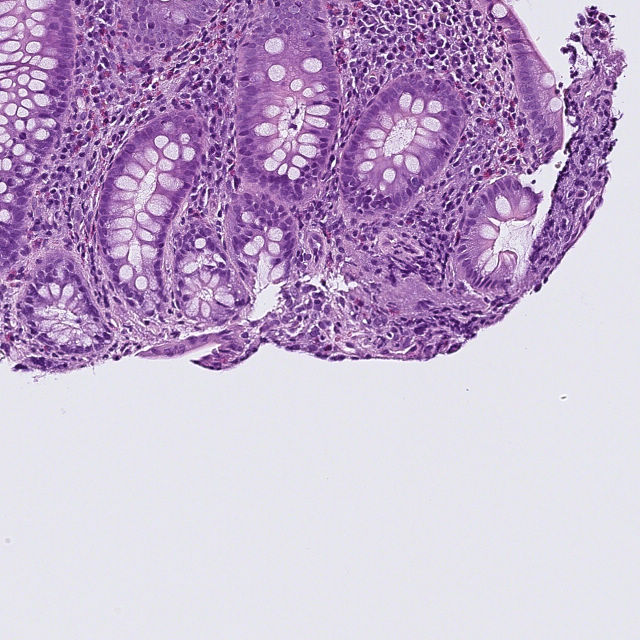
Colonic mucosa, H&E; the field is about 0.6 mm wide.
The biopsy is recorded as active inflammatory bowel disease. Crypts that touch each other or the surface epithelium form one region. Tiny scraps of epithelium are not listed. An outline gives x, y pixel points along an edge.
Epithelium makes up about 45% of the tissue, in 8 regions, 4 cut by the border.
Epithelium:
71,0 0,0 0,277 19,258 38,175 69,112
189,111 164,114 138,131 102,186 99,253 116,289 141,313 160,311 168,302 166,241 205,154 203,128
124,2 131,19 130,32 134,42 144,52 155,53 179,45 194,35 216,12 223,0
343,0 279,0 241,47 236,131 244,189 227,216 225,242 220,245 203,227 188,232 172,267 183,315 222,330 153,346 140,357 170,358 217,344 199,366 223,371 240,364 254,331 229,318 247,303 260,260 268,260 270,274 281,272 274,283 290,279 297,229 281,203 308,199 330,154 342,90 326,10 333,0
447,82 411,74 373,102 342,157 346,213 366,220 403,210 442,170 466,124 463,103; excluding 414,132 413,137 402,150 389,156 385,154 386,142 391,139 392,132 396,127
478,0 505,34 514,61 520,106 544,157 550,160 564,142 563,112 552,106 560,92 554,83 549,84 546,80 552,72 505,0
55,250 35,268 17,308 31,335 47,350 78,357 99,353 113,331 74,258
513,176 497,180 477,197 455,238 453,258 457,272 474,289 488,295 509,295 520,287 515,275 517,255 510,250 494,252 500,224 530,221 541,202 538,193